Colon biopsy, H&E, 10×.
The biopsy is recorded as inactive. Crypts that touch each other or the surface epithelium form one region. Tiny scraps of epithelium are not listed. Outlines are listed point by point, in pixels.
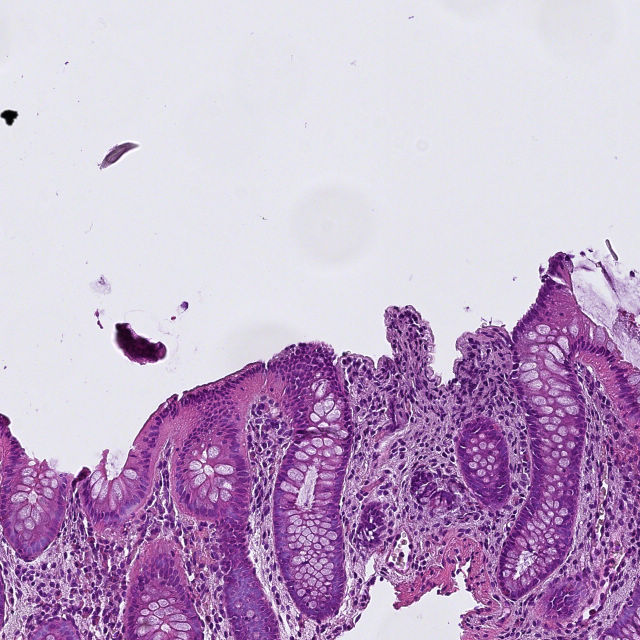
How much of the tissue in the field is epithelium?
About 45%.
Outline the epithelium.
565,253 550,261 536,302 507,340 510,384 524,412 533,463 530,496 496,569 502,594 512,600 544,582 563,563 574,539 588,424 578,364 593,369 639,435 639,370 582,311 574,295 573,258
318,343 302,343 174,395 146,422 114,477 100,464 76,478 90,522 100,531 116,531 146,500 160,453 174,442 172,495 182,512 217,529 222,599 234,639 282,639 249,545 253,478 246,423 259,394 273,397 292,427 272,497 273,542 284,586 299,611 318,622 333,616 346,594 341,499 356,426 342,374
0,414 0,523 11,546 31,560 57,537 72,479 31,458 12,434 9,420
378,502 367,505 359,521 361,544 370,550 376,548 385,535 386,516
498,425 477,417 462,430 456,449 465,484 438,471 419,469 408,484 413,497 446,510 467,504 472,492 487,506 496,509 505,504 511,493 510,451
80,637 69,622 62,619 55,619 39,626 26,639 80,639
149,546 130,574 125,638 205,639 180,554 165,541
587,573 569,573 548,585 539,601 539,611 546,620 557,625 579,614 593,586
639,582 617,619 599,639 639,639